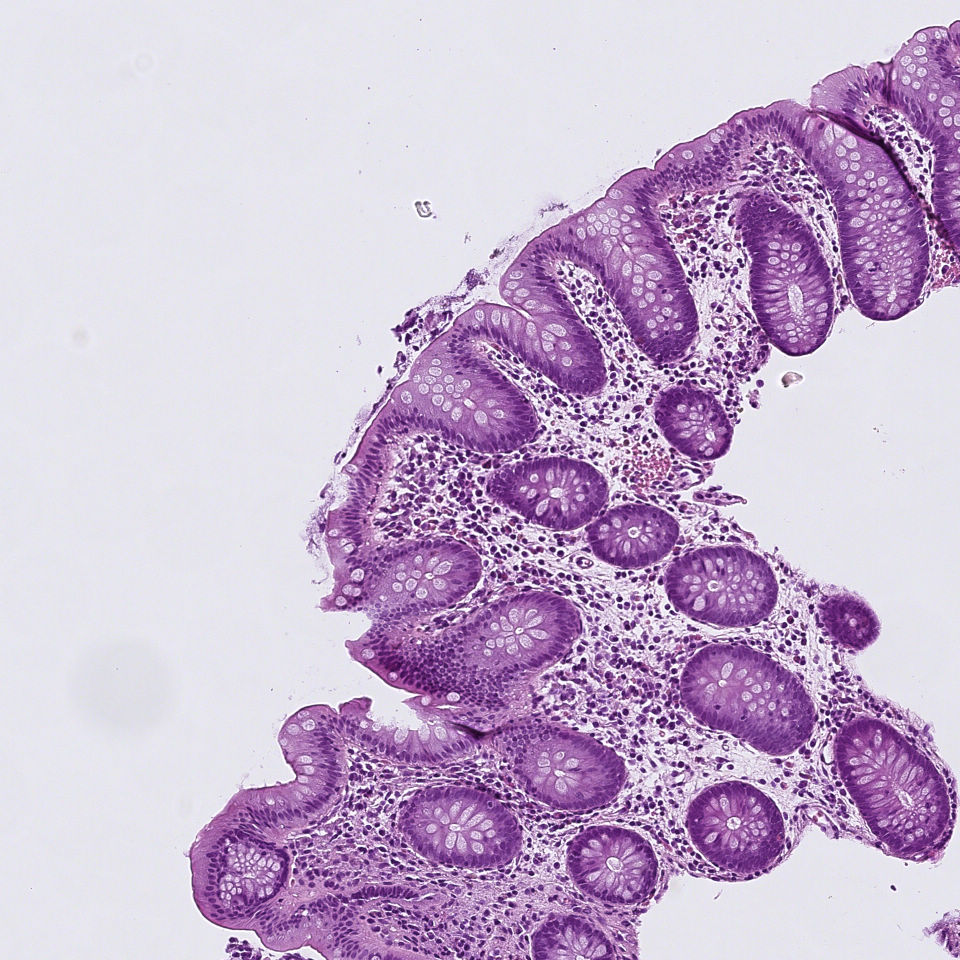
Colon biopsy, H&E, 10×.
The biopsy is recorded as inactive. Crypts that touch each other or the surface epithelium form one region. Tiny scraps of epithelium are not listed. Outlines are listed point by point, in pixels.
Epithelium makes up about 55% of the tissue, in 14 regions, 3 cut by the border.
Epithelium:
959,21 920,29 912,47 888,62 828,76 809,107 784,100 742,111 673,147 652,168 629,172 591,206 523,249 500,279 504,304 481,301 431,337 343,468 344,500 320,527 334,567 326,608 363,612 371,621 350,643 351,656 389,686 411,693 407,703 428,732 378,725 367,697 337,708 310,705 292,715 278,739 294,778 239,792 191,851 193,897 206,919 252,931 264,946 284,953 281,959 315,959 303,956 302,947 325,959 428,959 383,946 365,924 365,912 375,904 420,905 420,888 367,884 309,900 282,898 292,863 280,841 335,802 346,777 348,746 427,766 490,748 512,762 533,798 555,810 593,809 621,791 628,774 612,749 523,712 536,677 581,632 581,617 569,601 545,591 505,596 427,642 414,635 426,618 475,588 482,566 471,548 446,538 401,545 375,539 371,515 395,454 417,433 489,454 512,452 534,436 538,419 531,402 480,343 504,346 570,392 589,396 604,386 602,349 559,285 561,263 601,281 648,357 663,363 683,356 700,320 659,221 659,206 671,196 724,185 736,158 762,141 794,147 828,190 845,279 862,314 884,322 908,314 930,265 924,208 902,161 863,118 875,104 893,108 932,146 937,230 959,250
750,191 736,224 751,257 753,311 765,336 786,355 811,354 835,318 830,271 802,217 770,194
664,393 655,406 655,418 669,442 701,462 725,455 733,428 715,397 688,383
608,484 586,462 556,456 505,467 490,477 487,492 534,523 555,531 571,531 587,523 608,498
649,504 616,507 593,523 588,541 594,554 627,570 640,569 665,557 681,530 673,516
666,573 671,602 700,622 732,629 750,627 765,619 778,600 779,586 771,566 742,546 704,547 676,561
833,597 821,609 822,619 830,634 848,647 860,650 868,646 877,637 880,628 871,609 849,595
686,665 680,697 701,723 773,756 794,752 810,737 816,720 810,695 766,654 718,644
856,720 834,742 840,776 873,834 895,856 921,853 948,825 943,778 896,729 870,717
400,814 399,825 413,849 449,866 506,865 523,843 518,822 492,794 468,787 419,790
590,828 567,852 568,872 579,889 619,906 646,897 659,875 650,844 633,830 614,825
726,781 707,788 689,805 686,827 709,860 746,874 780,853 785,825 775,803 761,790
228,939 225,952 229,957 223,959 264,959 262,956 263,949 255,948 246,939 239,940 235,936
532,939 534,959 616,959 607,936 573,915 552,914